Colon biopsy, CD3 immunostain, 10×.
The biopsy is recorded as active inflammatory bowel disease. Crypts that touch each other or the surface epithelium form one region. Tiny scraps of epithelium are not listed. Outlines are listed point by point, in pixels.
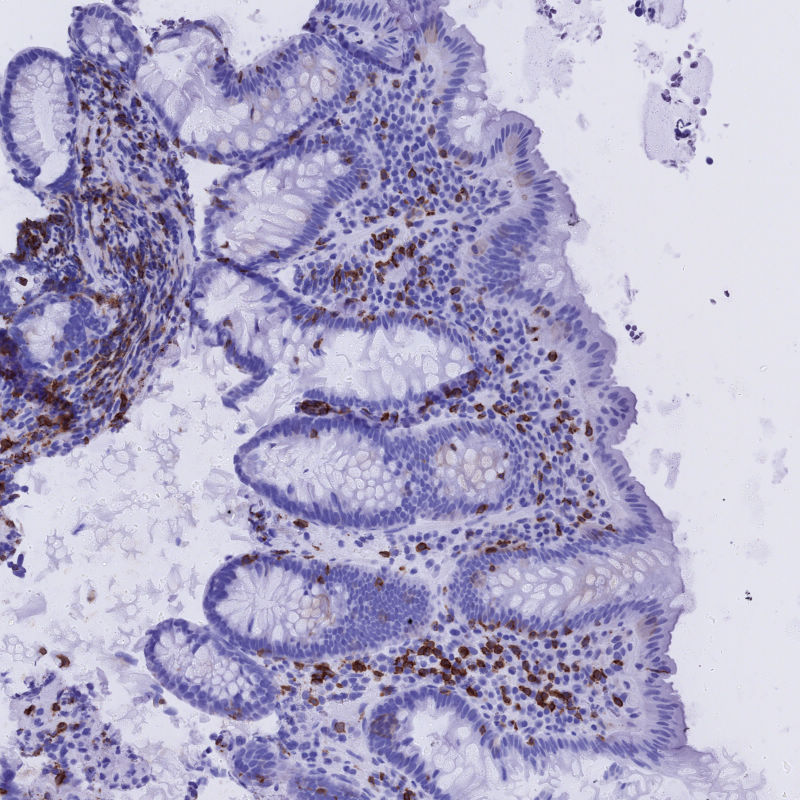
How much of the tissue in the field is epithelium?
About 50%.
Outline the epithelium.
(36, 46) (19, 53) (6, 68) (1, 139) (12, 163) (29, 182) (66, 197) (77, 188) (79, 178) (77, 80) (68, 58)
(82, 7) (71, 24) (80, 53) (135, 91) (177, 148) (233, 169) (209, 191) (205, 260) (152, 366) (160, 377) (183, 356) (206, 358) (218, 348) (244, 376) (220, 398) (224, 410) (260, 427) (232, 459) (241, 494) (290, 517) (359, 533) (459, 524) (502, 512) (526, 476) (517, 441) (496, 421) (461, 418) (390, 434) (354, 412) (463, 396) (488, 361) (443, 320) (396, 309) (343, 314) (269, 275) (310, 249) (377, 175) (363, 139) (311, 131) (382, 77) (431, 56) (440, 73) (440, 154) (514, 182) (517, 200) (473, 245) (464, 282) (494, 305) (525, 311) (573, 365) (589, 450) (616, 519) (552, 546) (489, 546) (458, 560) (446, 599) (471, 625) (534, 639) (633, 629) (640, 720) (607, 735) (501, 734) (462, 696) (424, 685) (374, 708) (370, 751) (434, 799) (570, 799) (561, 777) (593, 790) (581, 799) (674, 799) (658, 795) (666, 778) (691, 795) (721, 796) (719, 756) (689, 742) (687, 708) (671, 678) (678, 672) (673, 632) (689, 612) (676, 526) (619, 447) (638, 422) (638, 397) (614, 373) (619, 344) (567, 254) (581, 216) (538, 147) (535, 121) (490, 100) (486, 48) (448, 13) (452, 0) (317, 0) (315, 14) (360, 28) (369, 42) (301, 33) (242, 67) (218, 22) (187, 19) (147, 43) (112, 7); excluding (427, 712) (436, 720) (443, 717) (446, 718) (444, 730) (441, 732) (434, 731) (429, 735) (430, 752) (428, 754) (422, 750) (421, 746) (415, 743) (415, 738) (413, 736) (415, 728) (414, 718) (418, 714); excluding (247, 403) (252, 399) (255, 403) (258, 402) (265, 387) (272, 379) (281, 373) (279, 366) (283, 364) (287, 367) (287, 373) (290, 380) (285, 384) (279, 385) (275, 388) (275, 392) (278, 395) (284, 394) (287, 398) (292, 400) (292, 407) (294, 409) (330, 409) (335, 413) (329, 416) (315, 414) (286, 414) (281, 417) (277, 417) (273, 413) (265, 415) (257, 410) (257, 406) (250, 407) (247, 405); excluding (346, 334) (356, 334) (358, 341) (362, 345) (362, 349) (355, 359) (357, 363) (364, 367) (360, 368) (357, 372) (361, 387) (359, 390) (352, 382) (347, 383) (341, 388) (330, 385) (327, 377) (323, 374) (327, 364) (327, 351) (334, 348) (338, 337)
(0, 258) (0, 316) (7, 325) (6, 341) (29, 371) (68, 372) (88, 359) (116, 327) (117, 314) (111, 308) (66, 291) (51, 295) (55, 278) (46, 266) (24, 258)
(431, 588) (388, 566) (237, 557) (207, 584) (210, 629) (170, 618) (149, 631) (143, 654) (153, 677) (138, 678) (132, 706) (167, 690) (208, 714) (259, 721) (274, 709) (278, 688) (239, 649) (311, 664) (393, 645) (424, 630) (434, 612)
(3, 752) (0, 756) (0, 798) (41, 799) (34, 785) (25, 782) (30, 772) (23, 760) (11, 753)
(233, 757) (233, 770) (242, 781) (263, 789) (271, 787) (276, 782) (284, 782) (293, 799) (370, 799) (352, 787) (336, 782) (325, 775) (307, 772) (294, 764) (281, 762) (260, 735)